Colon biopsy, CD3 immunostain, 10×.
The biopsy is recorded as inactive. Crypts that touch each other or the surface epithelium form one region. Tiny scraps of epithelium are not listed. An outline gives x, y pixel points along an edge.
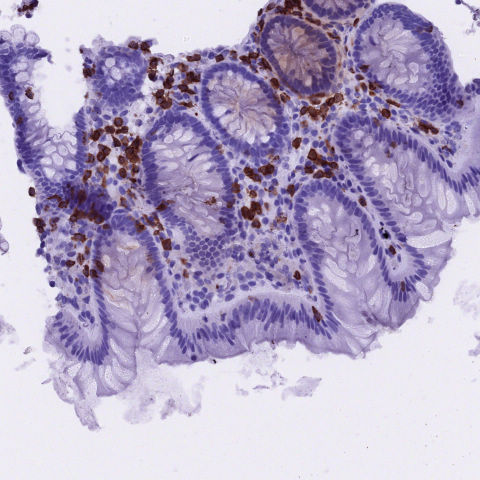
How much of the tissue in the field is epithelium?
About 65%.
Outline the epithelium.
0,33 0,92 36,191 52,208 100,224 91,270 97,330 87,331 63,307 45,323 42,346 57,356 52,382 66,403 126,393 143,363 192,365 265,344 298,343 313,354 364,350 379,331 398,329 431,299 454,252 452,229 479,217 479,111 465,157 454,170 416,138 347,111 336,124 335,145 402,247 404,269 391,269 374,225 357,203 317,179 299,191 293,208 317,302 261,293 215,312 184,316 149,231 131,215 112,216 109,195 85,180 90,154 83,110 65,130 44,116 33,80 49,51 32,31
107,46 94,59 88,71 88,81 93,94 104,104 124,107 138,99 147,65 134,50
169,112 139,146 146,195 196,271 244,271 242,250 232,244 238,188 222,147 192,116
209,68 201,82 200,103 224,144 251,159 283,157 289,124 274,89 236,63
268,20 261,29 259,45 281,82 300,96 326,94 338,70 338,53 329,38 292,16
302,0 305,5 315,14 320,17 332,20 341,20 350,17 361,9 367,1
375,8 352,41 352,56 375,88 432,121 465,117 473,99 460,83 436,27 402,4